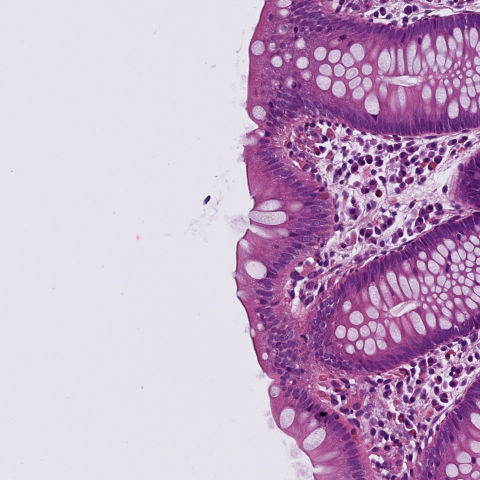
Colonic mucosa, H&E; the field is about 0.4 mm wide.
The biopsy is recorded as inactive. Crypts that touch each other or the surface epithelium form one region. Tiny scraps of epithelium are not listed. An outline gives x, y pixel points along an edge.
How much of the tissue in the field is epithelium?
About 65%.
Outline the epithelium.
(265, 0) (248, 50) (246, 110) (256, 126) (243, 158) (253, 208) (235, 287) (272, 415) (315, 479) (379, 479) (316, 376) (384, 373) (478, 330) (479, 213) (355, 268) (298, 313) (290, 272) (328, 240) (335, 209) (291, 161) (286, 140) (315, 119) (406, 138) (478, 128) (479, 12) (397, 26) (342, 15) (328, 0)
(479, 150) (460, 166) (453, 184) (455, 196) (466, 205) (479, 208)
(479, 374) (447, 414) (411, 475) (400, 479) (479, 479)